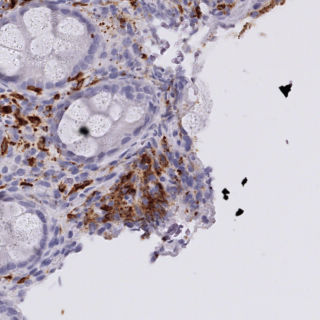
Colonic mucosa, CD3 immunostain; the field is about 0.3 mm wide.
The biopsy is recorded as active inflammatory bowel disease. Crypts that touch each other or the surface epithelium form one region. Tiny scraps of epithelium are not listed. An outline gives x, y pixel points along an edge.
Epithelium:
54,0 35,0 0,19 0,54 5,54 2,48 9,51 11,61 6,65 0,59 2,85 24,93 60,91 97,61 103,43 100,27 81,10
155,87 142,80 93,84 75,91 57,106 49,123 49,137 56,151 77,166 92,166 116,157 145,136 159,115 161,105
178,77 173,82 174,99 171,106 180,119 185,121 195,108 195,101 199,96 199,88 191,78
1,190 0,277 30,268 43,258 51,239 51,222 32,199
Epithelium makes up about 35% of the tissue, in 4 regions, 2 cut by the border.